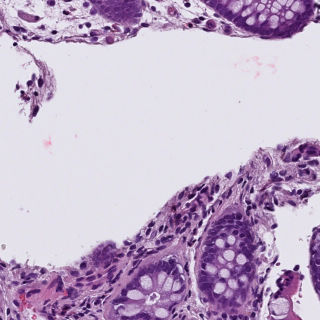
Colon biopsy, H&E, 10×.
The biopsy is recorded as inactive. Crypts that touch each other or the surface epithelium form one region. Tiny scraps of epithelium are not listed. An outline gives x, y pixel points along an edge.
Epithelium makes up about 30% of the tissue, in 6 regions, 5 cut by the border.
Epithelium:
89,0 95,11 103,18 121,25 136,23 143,13 144,7 141,0
199,0 244,32 269,40 301,31 315,9 313,0
236,205 210,224 197,253 197,286 220,311 237,309 248,300 258,270 255,232
314,230 310,241 309,272 311,276 311,281 319,299 319,227
178,263 163,258 145,263 115,292 106,308 107,319 172,319 188,291
294,272 287,272 279,280 277,289 268,303 269,319 302,319 295,311 295,296 300,280